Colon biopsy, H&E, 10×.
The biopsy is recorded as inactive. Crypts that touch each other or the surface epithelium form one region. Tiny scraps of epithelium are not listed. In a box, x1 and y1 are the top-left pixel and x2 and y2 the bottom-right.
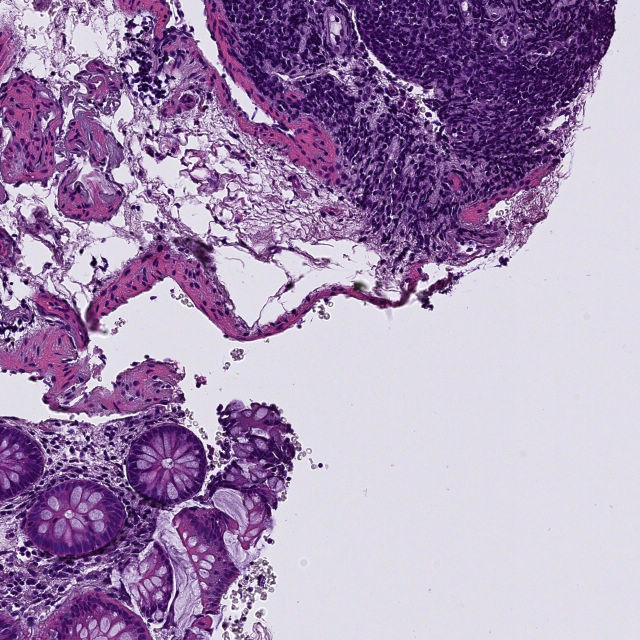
Epithelium:
x1=0 y1=424 x2=45 y2=503
x1=24 y1=480 x2=126 y2=558
x1=39 y1=402 x2=292 y2=639
x1=0 y1=613 x2=30 y2=639
Epithelium makes up about 15% of the tissue, in 4 regions, 3 cut by the border.